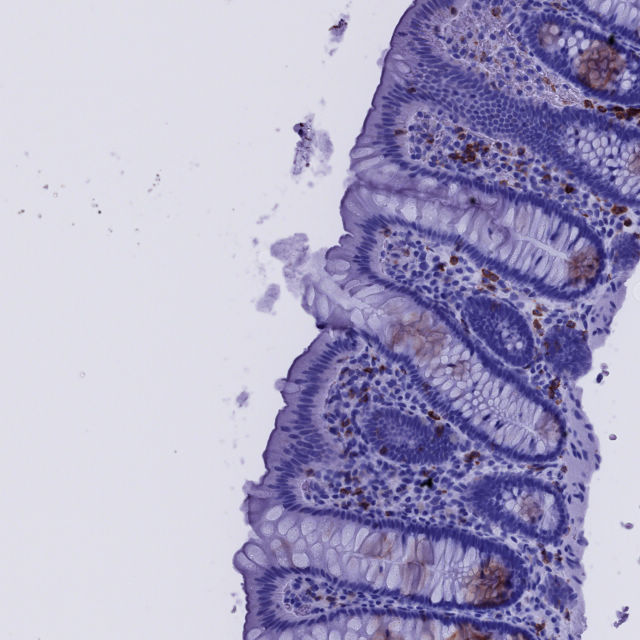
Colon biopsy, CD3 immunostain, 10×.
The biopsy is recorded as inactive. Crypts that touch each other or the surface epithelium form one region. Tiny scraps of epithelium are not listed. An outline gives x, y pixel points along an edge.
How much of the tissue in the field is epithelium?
About 65%.
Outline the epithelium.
(465, 0) (415, 0) (400, 19) (350, 152) (350, 184) (340, 204) (343, 234) (323, 259) (294, 277) (318, 335) (281, 383) (283, 408) (263, 454) (265, 471) (245, 502) (251, 535) (233, 559) (246, 599) (243, 639) (535, 639) (504, 622) (394, 608) (341, 607) (298, 619) (282, 601) (283, 586) (306, 575) (346, 592) (489, 611) (513, 604) (530, 581) (523, 560) (502, 543) (451, 526) (315, 507) (300, 487) (337, 458) (321, 418) (323, 398) (340, 364) (365, 344) (399, 364) (433, 409) (493, 452) (551, 462) (565, 450) (567, 423) (557, 407) (493, 360) (443, 307) (380, 271) (383, 242) (402, 228) (556, 302) (584, 298) (604, 278) (602, 240) (554, 201) (412, 162) (407, 124) (423, 108) (525, 147) (594, 194) (639, 208) (639, 130) (594, 111) (520, 97) (450, 58) (441, 30)
(526, 22) (528, 46) (558, 75) (602, 101) (639, 104) (639, 57) (633, 50) (560, 15) (541, 13)
(569, 0) (601, 26) (639, 46) (639, 0)
(636, 232) (620, 234) (612, 243) (611, 272) (615, 276) (629, 278) (639, 265) (639, 234)
(467, 299) (463, 313) (473, 330) (494, 352) (514, 365) (526, 365) (532, 360) (534, 336) (527, 320) (518, 310) (483, 296)
(555, 327) (545, 336) (545, 360) (559, 374) (577, 379) (591, 368) (588, 338) (583, 331) (572, 326)
(364, 422) (364, 434) (373, 451) (395, 462) (440, 464) (457, 449) (455, 435) (448, 428) (427, 424) (397, 409) (376, 408)
(469, 486) (468, 503) (475, 515) (513, 533) (555, 544) (569, 530) (565, 498) (552, 484) (524, 475) (487, 474)
(549, 577) (543, 586) (545, 598) (563, 613) (572, 612) (578, 604) (578, 596) (573, 586) (565, 577)